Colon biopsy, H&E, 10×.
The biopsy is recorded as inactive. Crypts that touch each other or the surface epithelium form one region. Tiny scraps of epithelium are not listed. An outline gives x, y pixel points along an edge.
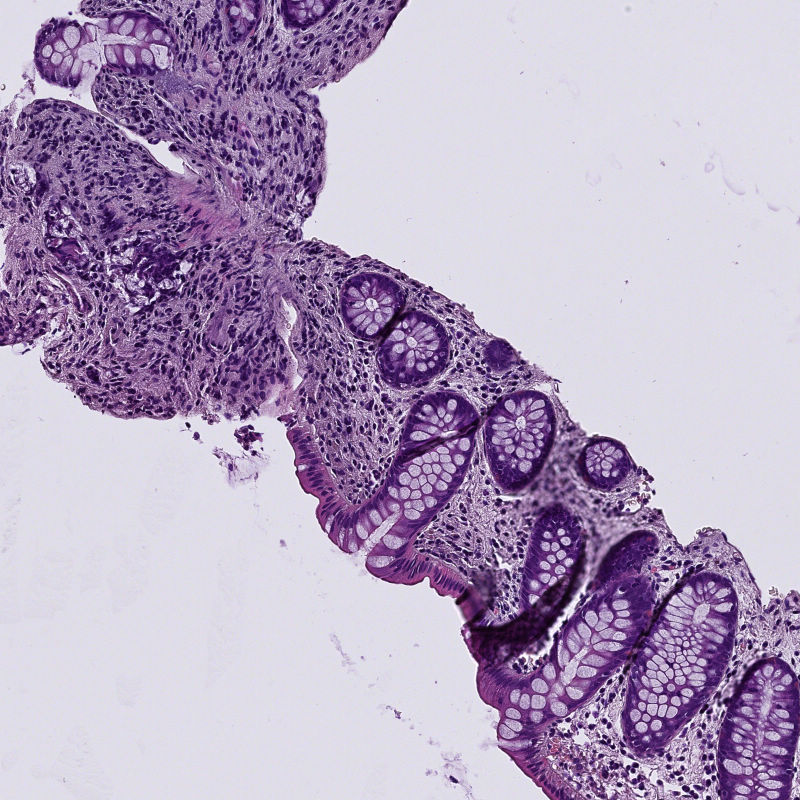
Epithelium:
(178, 39) (145, 11) (107, 11) (83, 23) (54, 19) (38, 34) (34, 62) (44, 80) (70, 90) (87, 78) (86, 68) (94, 65) (150, 78) (167, 72) (176, 61)
(265, 0) (224, 0) (223, 17) (227, 35) (232, 42) (243, 43) (257, 30) (262, 19)
(282, 18) (291, 28) (304, 30) (326, 18) (341, 0) (281, 0)
(351, 278) (340, 293) (340, 314) (352, 334) (376, 350) (382, 378) (399, 388) (426, 382) (443, 372) (451, 354) (451, 341) (444, 326) (432, 315) (411, 307) (401, 287) (391, 278) (374, 272)
(495, 340) (485, 348) (484, 360) (493, 369) (500, 372) (512, 365) (515, 352) (506, 341)
(288, 422) (295, 473) (304, 492) (318, 501) (315, 513) (331, 541) (352, 554) (387, 525) (369, 549) (368, 571) (395, 585) (427, 579) (431, 589) (454, 601) (477, 663) (477, 689) (498, 712) (501, 748) (549, 799) (586, 799) (549, 760) (548, 726) (583, 707) (626, 661) (631, 661) (621, 725) (641, 758) (662, 751) (720, 684) (736, 640) (738, 595) (729, 579) (705, 571) (678, 582) (651, 617) (655, 596) (643, 568) (659, 541) (647, 530) (627, 535) (608, 551) (596, 578) (602, 592) (565, 623) (531, 674) (517, 674) (509, 666) (477, 587) (417, 551) (418, 535) (454, 496) (472, 463) (481, 422) (460, 394) (433, 392) (412, 407) (382, 487) (362, 505) (339, 493) (311, 429)
(536, 390) (509, 393) (486, 412) (488, 464) (499, 486) (511, 493) (520, 492) (541, 473) (558, 430) (552, 403)
(562, 503) (544, 508) (532, 533) (520, 584) (521, 636) (526, 641) (547, 633) (577, 594) (586, 570) (586, 535) (578, 516)
(595, 436) (579, 452) (576, 471) (587, 485) (607, 492) (623, 484) (633, 462) (622, 443) (606, 436)
(780, 658) (753, 664) (729, 700) (716, 754) (721, 799) (791, 798) (799, 679)
Epithelium makes up about 35% of the tissue, in 10 regions, 4 cut by the border.